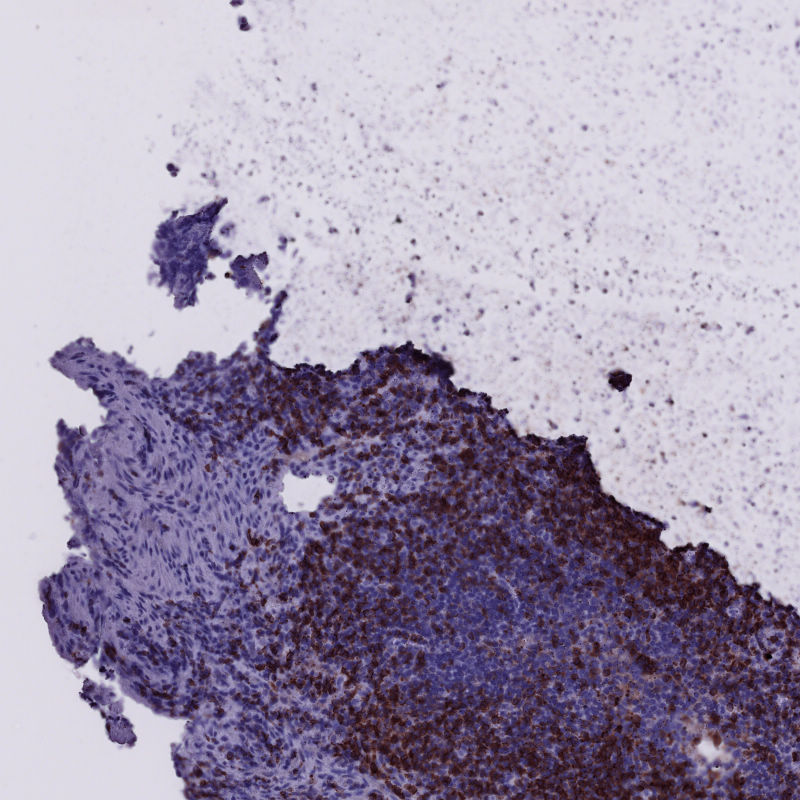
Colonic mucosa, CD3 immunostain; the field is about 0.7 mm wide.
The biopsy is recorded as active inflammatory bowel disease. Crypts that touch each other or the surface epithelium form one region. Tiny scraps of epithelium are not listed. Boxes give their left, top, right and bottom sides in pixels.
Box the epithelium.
left=230, top=253, right=268, bottom=291
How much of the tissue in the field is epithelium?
Under 5%.